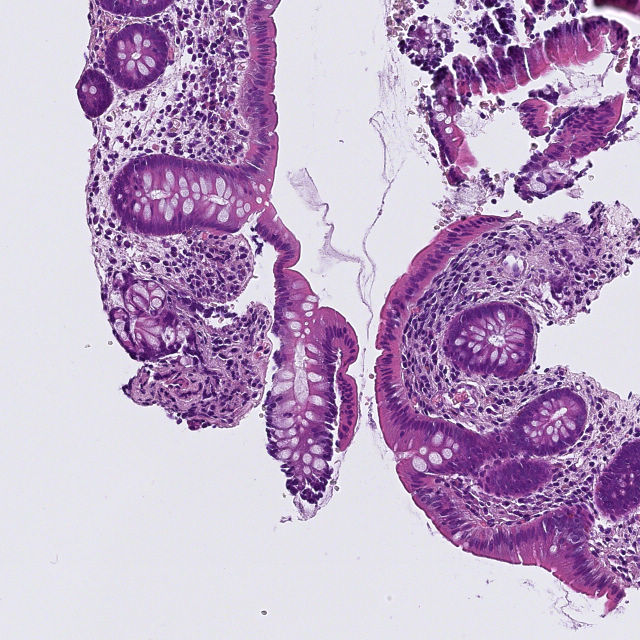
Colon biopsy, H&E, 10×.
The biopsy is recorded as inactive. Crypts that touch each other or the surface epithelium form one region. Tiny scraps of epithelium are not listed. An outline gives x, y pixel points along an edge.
Epithelium:
(87, 70) (76, 85) (76, 94) (86, 115) (96, 117) (107, 110) (114, 93) (104, 75) (95, 70)
(99, 0) (107, 10) (115, 14) (132, 15) (137, 17) (145, 17) (163, 11) (173, 0)
(154, 25) (128, 25) (115, 33) (107, 44) (107, 72) (120, 87) (143, 88) (162, 75) (168, 63) (170, 44)
(254, 0) (246, 18) (250, 54) (239, 90) (239, 106) (250, 130) (243, 159) (226, 166) (169, 154) (140, 155) (117, 175) (110, 199) (122, 224) (141, 235) (210, 231) (227, 236) (251, 223) (252, 231) (274, 249) (272, 334) (279, 347) (264, 406) (267, 450) (281, 463) (289, 489) (313, 502) (333, 473) (329, 462) (334, 444) (346, 448) (356, 432) (361, 408) (348, 370) (360, 347) (351, 324) (320, 305) (307, 279) (294, 268) (301, 245) (271, 201) (279, 151) (273, 14) (282, 0)
(628, 30) (618, 21) (599, 15) (560, 23) (542, 40) (528, 47) (510, 46) (510, 40) (504, 34) (512, 33) (516, 27) (513, 0) (482, 0) (493, 10) (499, 29) (485, 14) (476, 34) (487, 34) (495, 43) (492, 52) (477, 61) (457, 57) (450, 66) (435, 71) (441, 58) (451, 52) (458, 41) (453, 40) (451, 27) (436, 17) (432, 23) (428, 22) (426, 15) (418, 17) (418, 27) (413, 21) (408, 29) (409, 37) (405, 41) (400, 39) (397, 47) (412, 65) (434, 74) (434, 93) (427, 99) (425, 110) (439, 147) (441, 163) (449, 168) (446, 175) (449, 184) (460, 187) (466, 179) (466, 170) (475, 164) (475, 158) (458, 127) (458, 116) (471, 96) (483, 94) (483, 85) (488, 94) (503, 94) (543, 76) (553, 67) (583, 64) (596, 58) (606, 48) (614, 53) (624, 50) (629, 44)
(622, 99) (614, 96) (596, 105) (572, 108) (548, 146) (537, 151) (521, 169) (514, 186) (516, 193) (526, 200) (541, 199) (570, 186) (573, 180) (563, 174) (568, 165) (604, 143) (620, 116)
(530, 98) (523, 101) (518, 109) (523, 126) (535, 138) (545, 134) (548, 130) (548, 111) (542, 101) (537, 98)
(635, 49) (630, 57) (626, 84) (630, 95) (639, 101) (639, 51)
(463, 215) (415, 256) (381, 309) (375, 339) (381, 352) (373, 371) (383, 438) (405, 489) (454, 546) (479, 557) (549, 570) (578, 593) (595, 600) (604, 596) (604, 606) (612, 611) (626, 593) (591, 549) (592, 522) (586, 510) (561, 507) (526, 525) (482, 526) (442, 484) (444, 476) (473, 475) (495, 457) (526, 453) (533, 458) (494, 466) (483, 484) (504, 497) (535, 491) (550, 476) (546, 458) (563, 453) (581, 437) (588, 419) (583, 398) (570, 388) (551, 390) (527, 404) (506, 429) (491, 434) (423, 416) (411, 404) (402, 378) (403, 329) (410, 310) (451, 259) (462, 257) (471, 242) (502, 223) (494, 214)
(112, 276) (111, 286) (120, 293) (123, 304) (111, 307) (108, 322) (120, 346) (133, 359) (153, 361) (197, 347) (197, 333) (183, 316) (171, 311) (163, 288) (152, 279) (124, 271)
(451, 323) (443, 350) (449, 361) (463, 371) (508, 380) (531, 366) (536, 350) (535, 326) (530, 315) (516, 305) (485, 303) (466, 310)
(639, 440) (627, 443) (598, 482) (596, 504) (611, 519) (627, 515) (639, 506)
Epithelium makes up about 45% of the tissue, in 12 regions, 5 cut by the border.